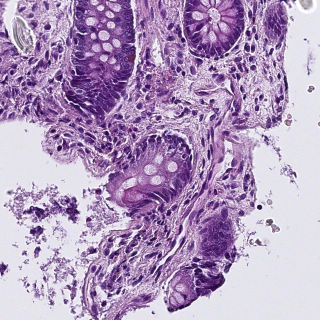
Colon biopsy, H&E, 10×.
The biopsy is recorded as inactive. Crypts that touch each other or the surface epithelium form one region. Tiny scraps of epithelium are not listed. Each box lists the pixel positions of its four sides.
Epithelium:
left=64, top=0, right=137, bottom=118
left=183, top=0, right=246, bottom=59
left=263, top=2, right=289, bottom=41
left=106, top=133, right=196, bottom=219
left=166, top=210, right=235, bottom=312
Epithelium makes up about 25% of the tissue, in 5 regions, 2 cut by the border.